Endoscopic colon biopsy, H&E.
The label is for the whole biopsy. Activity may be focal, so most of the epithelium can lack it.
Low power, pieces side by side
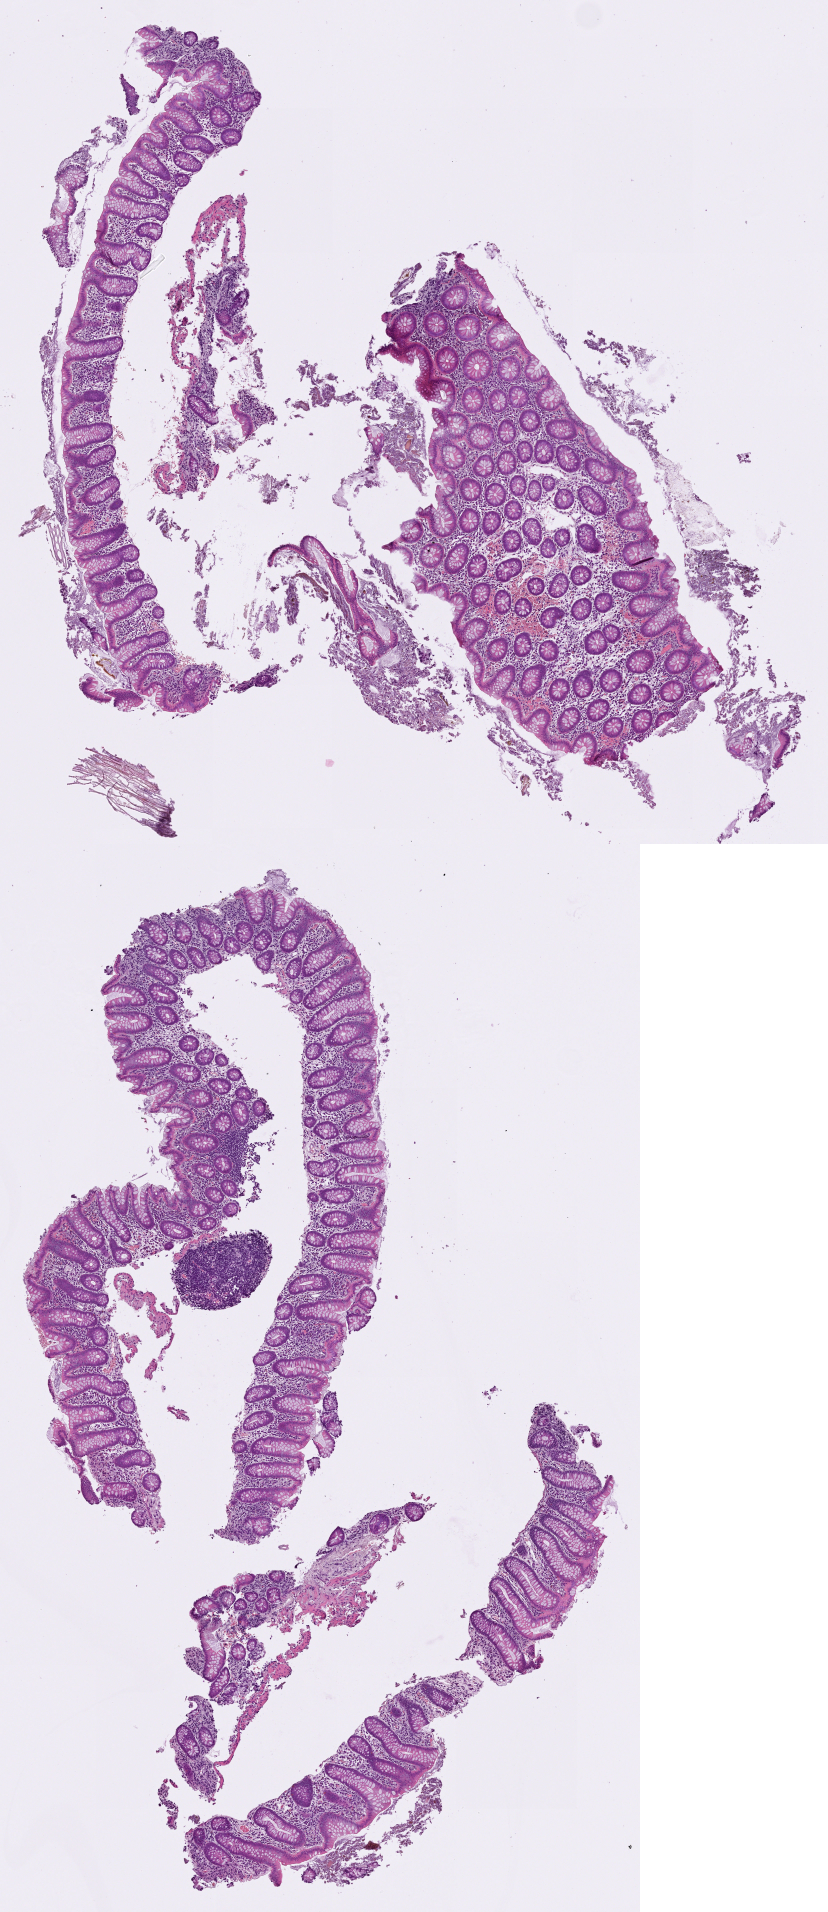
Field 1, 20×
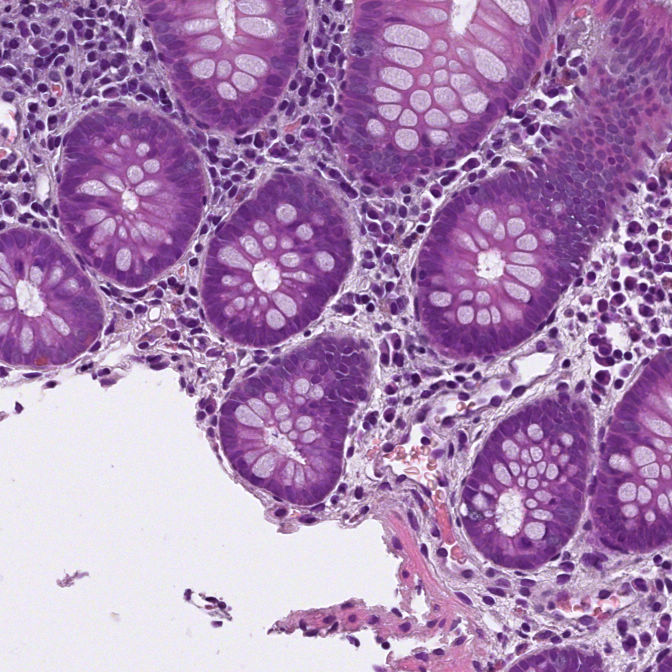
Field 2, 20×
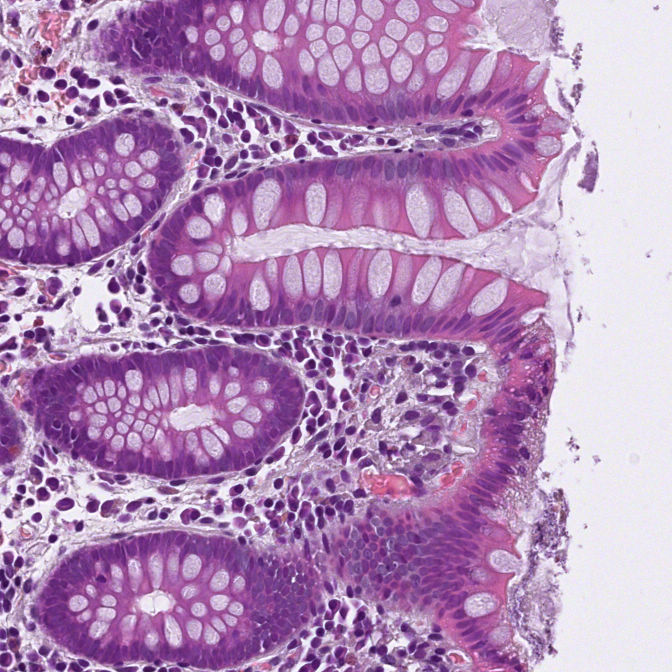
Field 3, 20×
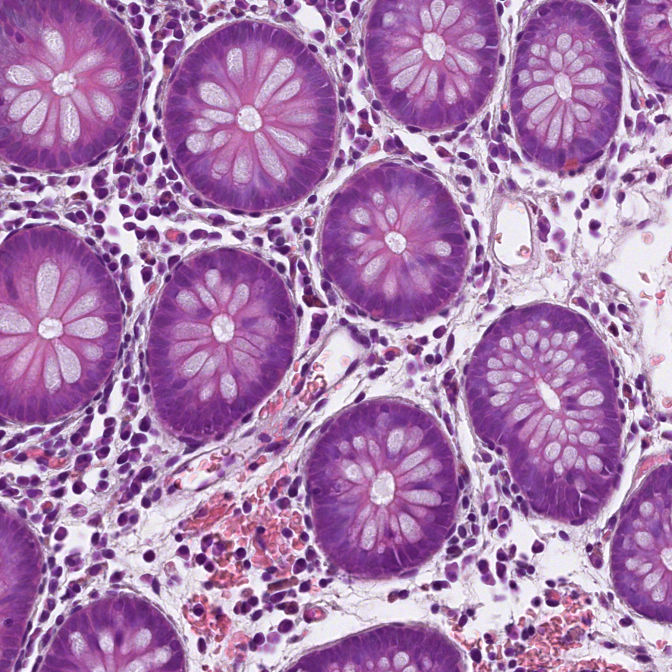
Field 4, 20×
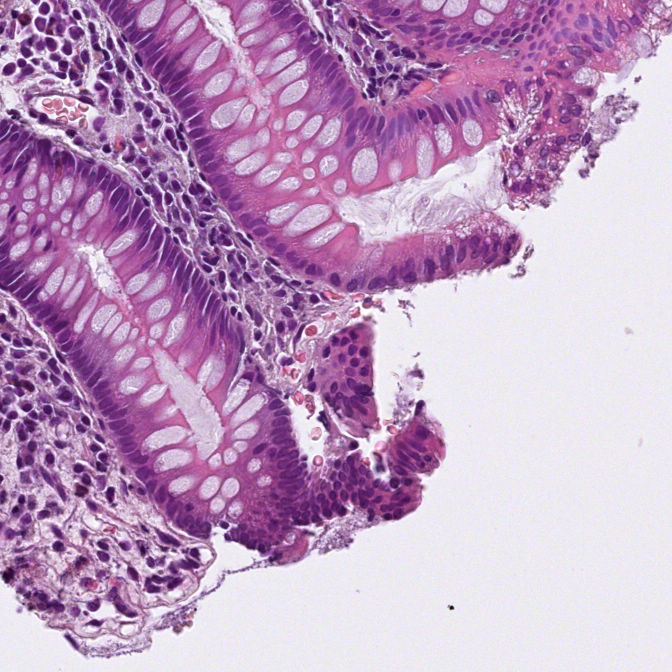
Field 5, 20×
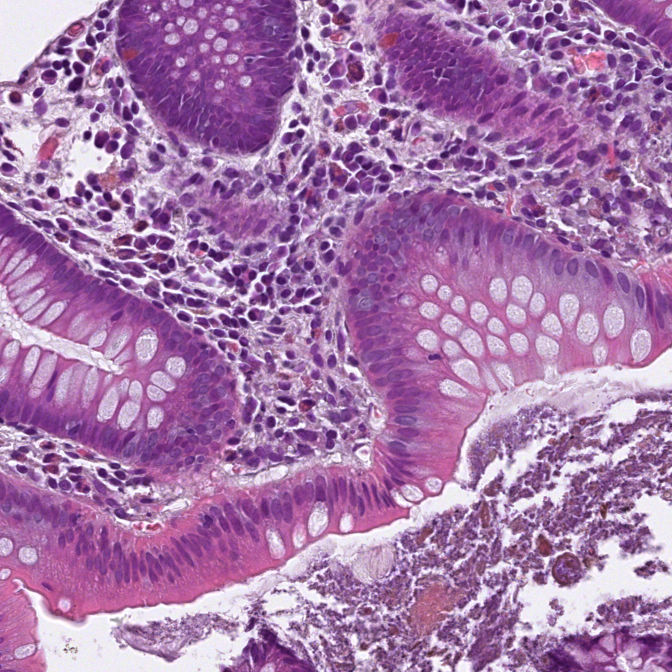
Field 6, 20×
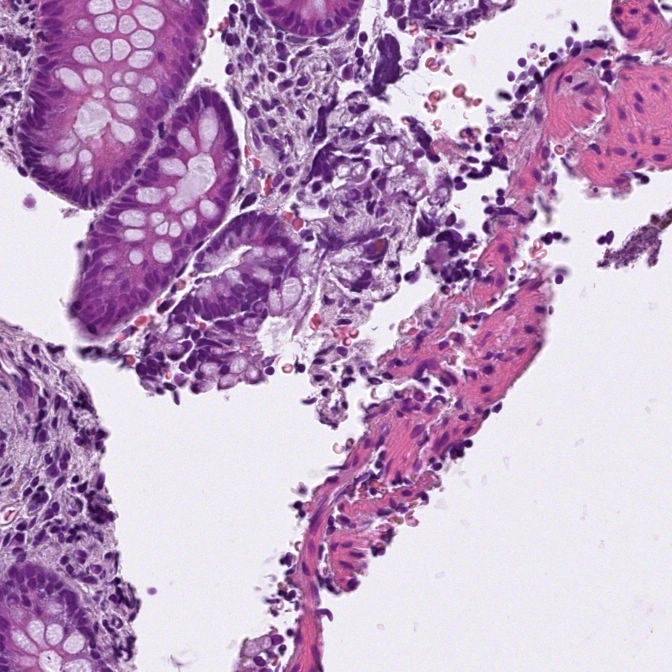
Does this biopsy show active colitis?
No active colitis: no neutrophils within the epithelium.